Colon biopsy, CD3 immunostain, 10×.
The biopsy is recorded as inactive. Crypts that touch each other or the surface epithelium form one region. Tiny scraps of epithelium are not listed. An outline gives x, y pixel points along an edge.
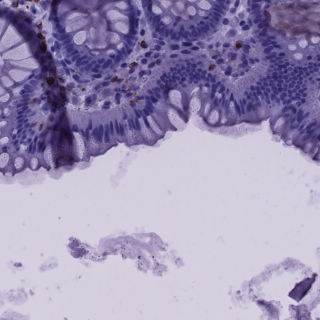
Epithelium makes up about 70% of the tissue, in 3 regions, 3 cut by the border.
Epithelium:
319,0 247,0 258,64 241,79 185,56 118,107 56,112 37,105 49,61 27,15 0,6 0,176 53,175 121,146 154,148 193,122 218,134 267,125 319,165
51,1 50,20 56,38 82,75 112,71 133,53 138,40 134,0
141,0 153,31 171,41 204,41 211,38 218,31 230,0